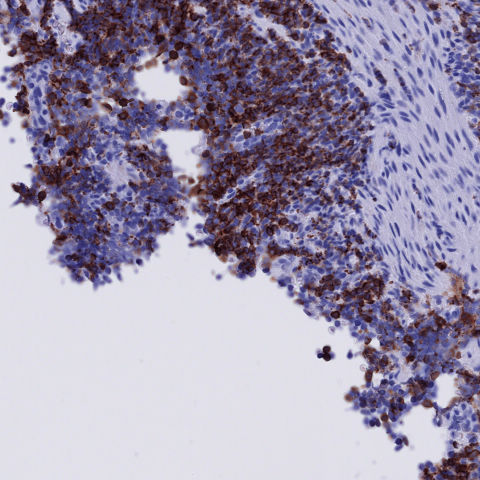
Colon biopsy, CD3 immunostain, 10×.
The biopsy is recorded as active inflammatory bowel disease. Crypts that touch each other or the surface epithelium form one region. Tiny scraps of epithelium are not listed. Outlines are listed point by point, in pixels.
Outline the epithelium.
There is no epithelium in this field.